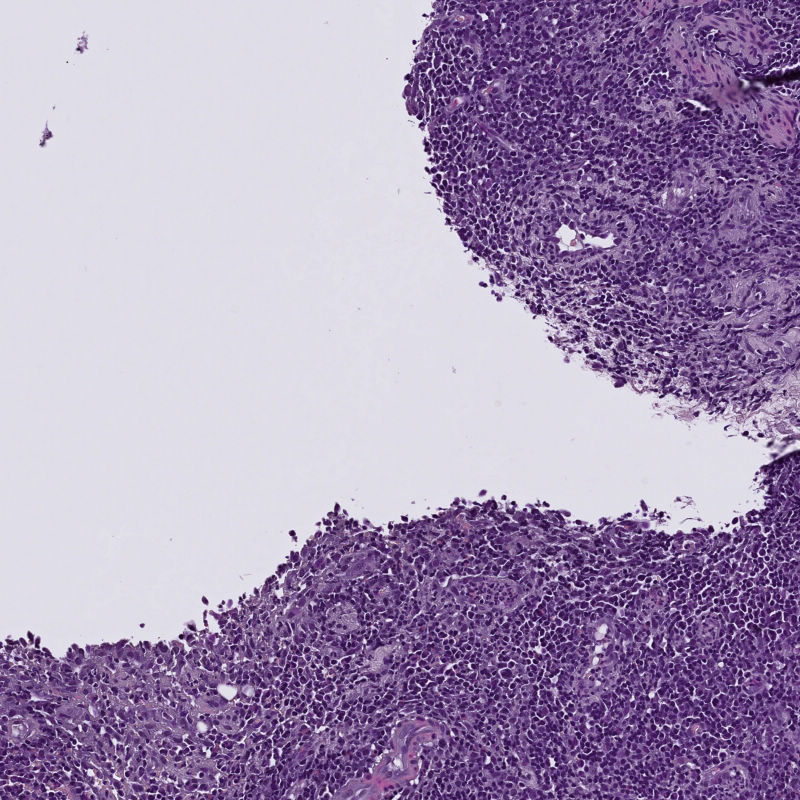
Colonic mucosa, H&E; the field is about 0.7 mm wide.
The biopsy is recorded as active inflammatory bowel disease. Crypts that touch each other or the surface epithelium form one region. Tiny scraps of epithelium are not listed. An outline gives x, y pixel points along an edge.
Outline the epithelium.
There is no epithelium in this field.